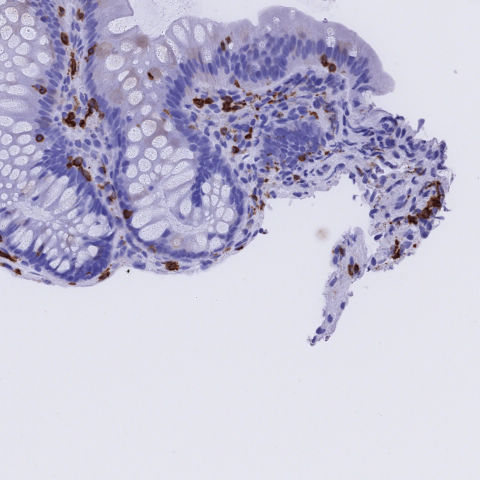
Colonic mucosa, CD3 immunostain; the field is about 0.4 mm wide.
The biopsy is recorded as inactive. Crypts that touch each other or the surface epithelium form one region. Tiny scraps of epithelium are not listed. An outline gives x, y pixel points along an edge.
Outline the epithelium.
0,245 69,286 98,278 112,260 117,219 56,119 70,12 82,25 80,81 108,132 126,230 179,263 220,258 247,215 231,165 193,119 202,86 257,89 298,69 335,70 355,115 387,114 374,98 394,81 357,32 289,6 255,23 184,15 150,35 124,25 135,16 130,0 0,0
324,130 310,122 273,130 263,141 262,165 267,170 302,167 327,144
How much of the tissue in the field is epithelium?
About 60%.